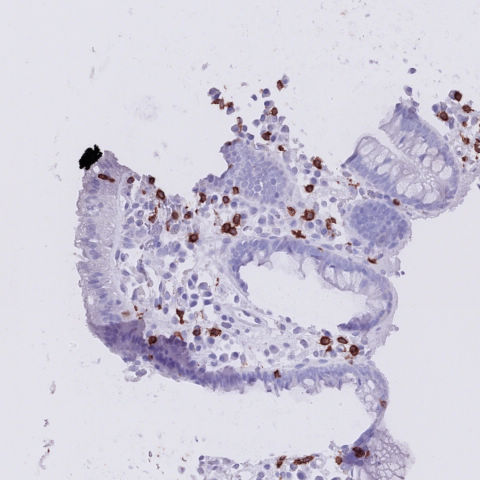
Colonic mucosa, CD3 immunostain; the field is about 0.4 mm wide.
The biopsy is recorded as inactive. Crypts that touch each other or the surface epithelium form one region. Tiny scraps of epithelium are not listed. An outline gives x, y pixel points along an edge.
Epithelium:
(403, 101) (397, 102) (389, 118) (379, 124) (394, 148) (367, 134) (344, 163) (349, 172) (394, 203) (364, 200) (347, 217) (350, 231) (376, 249) (394, 250) (413, 231) (412, 223) (395, 204) (421, 213) (441, 213) (453, 205) (461, 187) (460, 161) (439, 131) (416, 107)
(87, 168) (76, 202) (78, 226) (74, 244) (81, 251) (76, 265) (85, 320) (94, 337) (126, 362) (141, 361) (163, 377) (187, 381) (212, 392) (243, 395) (260, 386) (276, 397) (282, 391) (296, 389) (313, 396) (324, 388) (340, 391) (344, 386) (352, 386) (374, 419) (346, 452) (342, 467) (368, 479) (405, 479) (413, 455) (407, 446) (394, 441) (384, 427) (390, 402) (389, 382) (374, 363) (346, 361) (292, 369) (263, 366) (209, 369) (193, 355) (182, 335) (163, 334) (136, 317) (117, 284) (113, 266) (115, 220) (124, 165) (109, 151)
(200, 180) (224, 195) (245, 197) (272, 206) (283, 205) (292, 195) (283, 165) (268, 151) (259, 151) (237, 137) (224, 142) (218, 152) (226, 164) (225, 170) (219, 175) (209, 173)
(227, 258) (229, 274) (242, 293) (249, 291) (248, 283) (241, 276) (242, 267) (254, 264) (269, 268) (278, 254) (284, 253) (296, 265) (300, 274) (303, 275) (306, 266) (310, 264) (330, 290) (362, 296) (366, 311) (339, 326) (347, 334) (369, 334) (389, 319) (397, 307) (394, 286) (385, 275) (364, 262) (343, 257) (304, 238) (291, 235) (245, 237) (236, 243)
Epithelium makes up about 45% of the tissue, in 4 regions, 1 cut by the border.